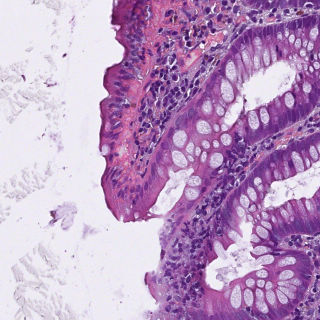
Colon biopsy, H&E, 10×.
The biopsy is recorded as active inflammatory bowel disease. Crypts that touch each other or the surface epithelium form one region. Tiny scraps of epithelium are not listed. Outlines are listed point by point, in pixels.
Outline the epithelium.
319,14 247,30 168,129 147,168 135,173 121,148 163,0 116,0 112,23 123,55 104,76 101,187 112,214 128,222 146,219 172,176 186,173 159,242 168,246 250,147 307,117 319,103; excluding 295,71 295,77 287,90 263,105 253,109 242,108 231,124 225,122 227,115 230,113 230,108 241,97 243,85 259,71 265,72 269,67 278,62 286,63
243,0 250,6 265,11 295,9 305,5 319,5 319,0
319,131 266,156 233,191 188,262 181,296 175,299 155,271 144,273 158,306 151,319 281,319 304,300 314,269 285,240 319,232 319,187 276,206 264,201 274,182 319,161; excluding 250,222 252,226 251,254 260,267 226,283 220,289 213,288 206,281 206,268 225,253 232,244 237,243 238,238 242,236 241,222
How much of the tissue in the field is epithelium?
About 60%.